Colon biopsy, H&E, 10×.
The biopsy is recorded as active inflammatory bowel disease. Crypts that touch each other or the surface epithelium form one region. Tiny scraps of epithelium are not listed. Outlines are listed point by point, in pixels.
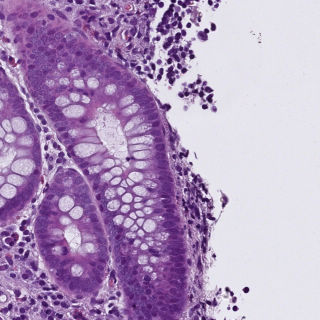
Epithelium:
0,68 0,222 5,222 36,193 43,154 39,130 17,87
9,0 5,20 25,82 83,173 60,170 38,209 35,233 49,273 77,296 95,293 110,257 106,226 127,318 182,319 188,247 154,96 47,6
Epithelium makes up about 55% of the tissue, in 2 regions, 2 cut by the border.